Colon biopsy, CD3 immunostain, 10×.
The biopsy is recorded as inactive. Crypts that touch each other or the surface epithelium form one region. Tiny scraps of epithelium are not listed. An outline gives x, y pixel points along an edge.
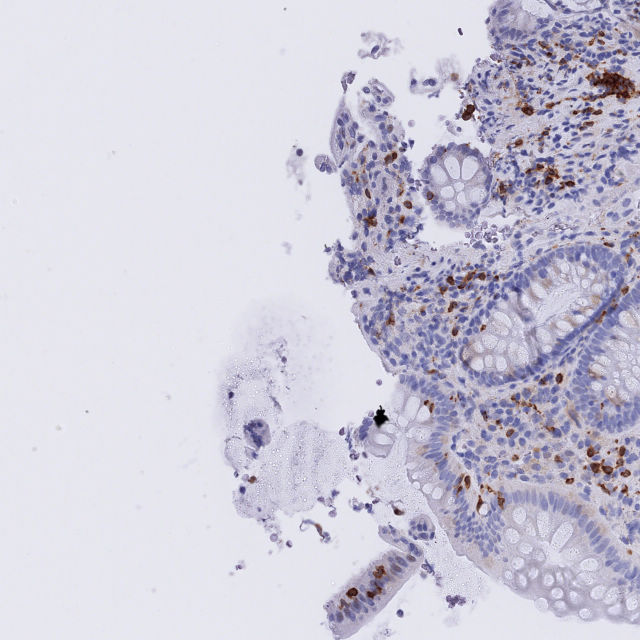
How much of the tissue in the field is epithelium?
About 35%.
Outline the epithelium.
489,33 506,42 524,43 559,17 601,13 611,0 497,0 489,10
440,145 424,163 423,194 439,221 452,229 470,228 492,201 494,176 480,150 465,143
559,246 501,287 463,333 458,358 478,386 502,387 539,373 596,327 574,372 572,415 616,435 639,421 639,281 623,296 629,272 616,252
401,373 392,403 369,412 354,440 380,460 399,450 408,479 419,482 434,515 413,517 408,529 390,523 377,529 389,550 323,607 332,636 349,638 371,622 440,532 458,556 517,595 543,600 559,618 587,612 587,622 604,618 639,626 639,557 595,508 557,488 476,491 450,448 460,425 455,396 425,376
258,418 245,422 243,426 244,437 252,446 251,448 246,447 245,453 251,459 256,459 258,456 257,451 270,440 268,425 262,419